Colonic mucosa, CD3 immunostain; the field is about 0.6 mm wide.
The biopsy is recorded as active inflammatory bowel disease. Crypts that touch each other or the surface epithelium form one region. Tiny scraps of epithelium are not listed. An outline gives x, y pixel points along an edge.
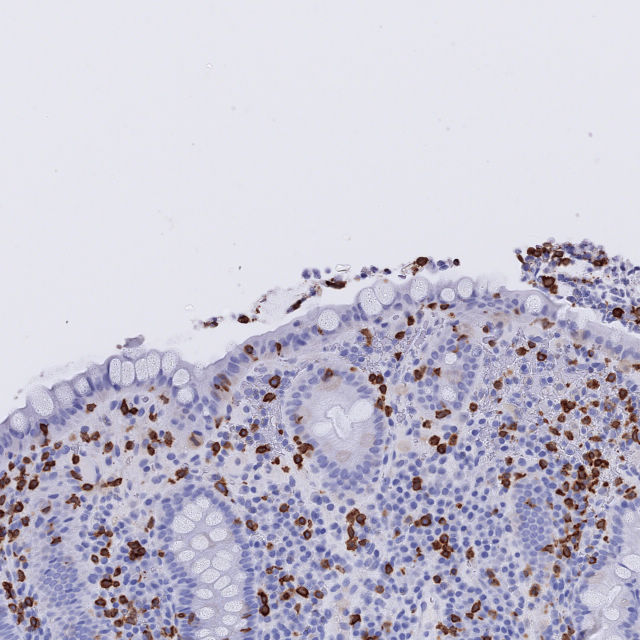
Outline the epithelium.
(639, 338) (581, 317) (539, 289) (494, 287) (490, 281) (482, 283) (467, 275) (435, 282) (411, 277) (399, 284) (386, 277) (363, 287) (350, 303) (319, 305) (273, 330) (250, 336) (203, 367) (169, 350) (144, 350) (141, 337) (129, 341) (121, 352) (47, 388) (44, 393) (50, 406) (45, 412) (28, 401) (0, 424) (0, 470) (14, 454) (63, 436) (100, 404) (127, 394) (159, 397) (167, 406) (174, 439) (193, 450) (213, 433) (235, 389) (258, 364) (294, 364) (347, 333) (379, 325) (408, 310) (476, 315) (497, 325) (527, 322) (555, 328) (616, 362) (622, 371) (639, 374)
(311, 366) (292, 389) (285, 415) (312, 472) (321, 476) (321, 486) (344, 496) (359, 490) (381, 464) (387, 444) (385, 407) (361, 373) (336, 363); excluding (369, 404) (370, 415) (367, 418) (353, 423) (351, 426) (350, 434) (357, 439) (357, 444) (354, 448) (349, 449) (347, 447) (347, 438) (341, 436) (335, 429) (329, 434) (319, 435) (316, 433) (315, 429) (318, 424) (332, 420) (329, 413) (334, 408) (339, 408) (347, 415) (357, 403) (366, 402)
(465, 331) (445, 333) (420, 369) (415, 401) (421, 410) (438, 418) (464, 409) (482, 371) (485, 349)
(185, 484) (162, 500) (155, 528) (175, 590) (176, 639) (261, 639) (258, 566) (245, 524) (214, 490)
(525, 478) (510, 494) (513, 534) (527, 571) (544, 576) (556, 558) (553, 498) (539, 479)
(639, 489) (612, 507) (607, 537) (574, 591) (575, 639) (639, 639) (639, 569) (627, 563) (639, 558)
(0, 577) (0, 639) (22, 639) (12, 620) (6, 588)
(54, 536) (35, 553) (33, 580) (57, 638) (112, 639) (91, 606) (91, 589) (64, 537)
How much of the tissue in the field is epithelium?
About 35%.